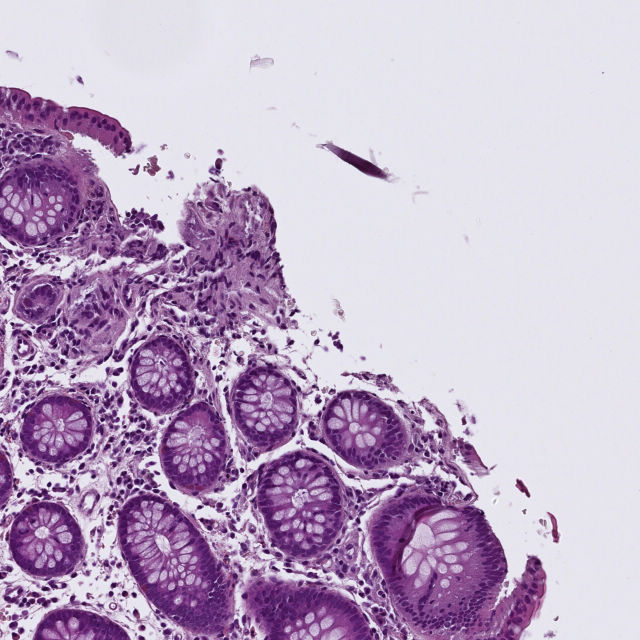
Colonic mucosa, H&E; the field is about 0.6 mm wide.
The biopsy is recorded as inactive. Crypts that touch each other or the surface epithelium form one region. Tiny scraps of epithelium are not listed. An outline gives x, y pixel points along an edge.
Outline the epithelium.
0,86 1,117 34,128 73,132 96,140 118,156 132,150 133,144 127,143 127,130 106,114 85,107 65,107 19,88
96,167 86,156 45,158 9,172 0,181 0,230 31,247 69,232 80,215 85,182
48,285 29,286 14,305 14,312 20,319 34,324 46,318 55,309 58,293
157,336 134,353 129,366 129,381 135,396 146,408 160,413 170,412 191,394 196,384 195,374 183,347 167,336
266,364 249,368 235,382 231,401 238,428 255,446 270,451 284,445 294,433 300,407 290,379
0,449 0,507 8,501 12,493 15,476 11,463
40,502 16,516 9,548 26,573 54,578 72,571 84,557 85,540 79,524 64,506
52,394 30,410 21,429 21,440 25,450 33,457 61,465 89,446 94,434 94,419 89,407 81,400 65,394
133,498 120,512 117,537 140,589 187,631 210,636 225,631 235,593 206,539 168,500 152,494
204,402 182,411 163,434 160,460 166,475 181,489 193,493 213,487 228,456 228,437 222,419
297,450 261,470 257,505 276,545 294,558 309,559 322,553 342,528 343,487 329,464
337,395 322,418 322,429 331,449 349,464 371,471 397,465 404,457 409,438 394,411 366,391 348,390
375,512 368,528 370,546 394,606 425,639 521,638 547,590 539,559 527,563 513,592 497,605 508,564 479,509 438,494 388,500
33,638 130,639 120,626 106,617 77,609 51,612 39,624
245,593 246,609 266,639 374,639 358,606 337,592 258,580
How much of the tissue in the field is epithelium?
About 40%.